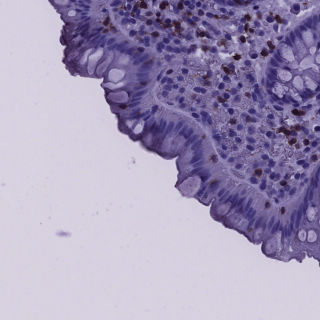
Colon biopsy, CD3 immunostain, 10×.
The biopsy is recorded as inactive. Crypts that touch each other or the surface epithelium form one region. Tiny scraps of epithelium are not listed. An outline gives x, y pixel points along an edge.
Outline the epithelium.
(48, 0) (62, 22) (66, 67) (100, 82) (122, 133) (174, 162) (175, 184) (184, 197) (207, 207) (213, 219) (272, 259) (312, 258) (319, 264) (319, 164) (297, 200) (275, 206) (224, 168) (202, 129) (155, 99) (156, 58) (103, 14) (101, 0)
(319, 8) (282, 38) (266, 64) (263, 86) (272, 103) (298, 106) (319, 94)
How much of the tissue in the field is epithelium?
About 45%.